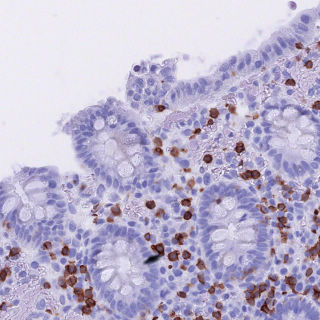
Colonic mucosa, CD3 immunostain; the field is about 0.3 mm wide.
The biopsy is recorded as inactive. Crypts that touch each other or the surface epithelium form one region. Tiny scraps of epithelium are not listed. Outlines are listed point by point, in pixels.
Epithelium makes up about 45% of the tissue, in 6 regions, 5 cut by the border.
Epithelium:
(319, 4) (292, 19) (257, 49) (234, 54) (208, 75) (178, 80) (177, 58) (161, 64) (142, 61) (128, 75) (125, 102) (110, 96) (73, 114) (59, 130) (71, 137) (80, 164) (122, 194) (161, 194) (172, 187) (172, 180) (137, 111) (166, 113) (205, 104) (237, 79) (299, 55) (319, 31)
(270, 100) (261, 112) (256, 132) (260, 149) (272, 168) (284, 175) (301, 178) (314, 174) (319, 169) (319, 118) (300, 104)
(25, 165) (0, 181) (0, 226) (25, 247) (48, 253) (68, 233) (69, 207) (56, 170)
(109, 224) (97, 233) (89, 250) (94, 286) (113, 310) (129, 318) (145, 315) (158, 298) (165, 269) (140, 232)
(220, 182) (200, 198) (201, 245) (217, 277) (243, 281) (262, 273) (270, 264) (269, 220) (246, 189) (236, 183)
(319, 311) (308, 301) (293, 298) (277, 305) (267, 313) (265, 319) (319, 319)